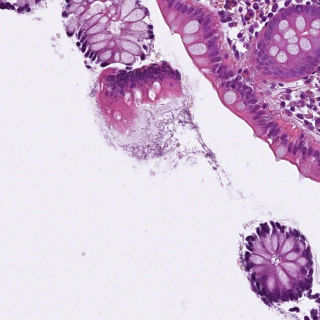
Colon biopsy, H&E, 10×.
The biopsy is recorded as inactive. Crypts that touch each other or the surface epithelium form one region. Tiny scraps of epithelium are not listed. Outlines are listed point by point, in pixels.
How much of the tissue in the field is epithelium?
About 60%.
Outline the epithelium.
0,9 23,14 33,11 48,0 0,0
65,1 67,33 101,68 97,103 115,126 130,124 142,106 183,94 183,77 170,65 133,66 154,38 150,12 139,0 130,8 129,0
155,0 166,24 179,35 194,66 212,85 222,104 242,119 276,158 319,183 319,140 287,119 249,83 231,57 214,13 193,0
319,6 293,5 266,25 249,53 249,65 259,80 288,83 314,72 319,65
263,224 245,244 243,265 252,289 271,303 297,300 314,280 309,244 297,230 278,223